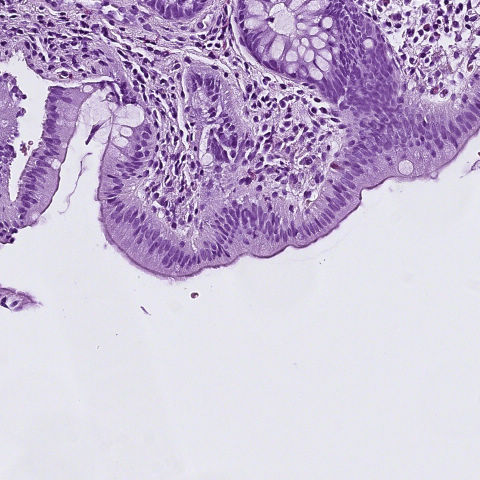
Colonic mucosa, H&E; the field is about 0.4 mm wide.
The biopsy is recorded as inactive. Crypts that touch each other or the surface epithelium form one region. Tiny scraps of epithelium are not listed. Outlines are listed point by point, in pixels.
Epithelium:
(479, 65) (458, 101) (438, 104) (405, 86) (385, 36) (348, 0) (238, 0) (241, 44) (261, 66) (315, 90) (339, 119) (345, 143) (317, 198) (304, 209) (227, 191) (212, 200) (191, 239) (170, 230) (134, 194) (155, 133) (150, 107) (125, 80) (49, 87) (41, 141) (28, 156) (12, 201) (13, 143) (26, 95) (12, 74) (0, 70) (0, 245) (12, 244) (47, 209) (84, 106) (105, 92) (108, 102) (137, 105) (143, 114) (140, 123) (123, 125) (108, 139) (96, 193) (105, 237) (133, 265) (179, 281) (243, 256) (269, 258) (288, 247) (304, 248) (361, 206) (364, 190) (387, 180) (438, 178) (479, 132)
(138, 0) (147, 8) (169, 21) (190, 20) (202, 12) (207, 7) (210, 0)
(195, 66) (185, 78) (185, 113) (193, 130) (194, 153) (204, 165) (239, 158) (246, 137) (231, 89) (219, 74)
(0, 283) (1, 307) (12, 312) (19, 312) (25, 309) (38, 307) (41, 304) (28, 291) (17, 290) (13, 287) (3, 286)
Epithelium makes up about 50% of the tissue, in 4 regions, 3 cut by the border.